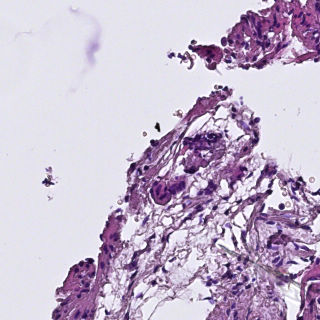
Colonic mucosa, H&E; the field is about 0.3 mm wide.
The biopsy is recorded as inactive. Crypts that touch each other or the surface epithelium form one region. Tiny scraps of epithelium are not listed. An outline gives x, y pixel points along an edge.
There is no epithelium in this field.